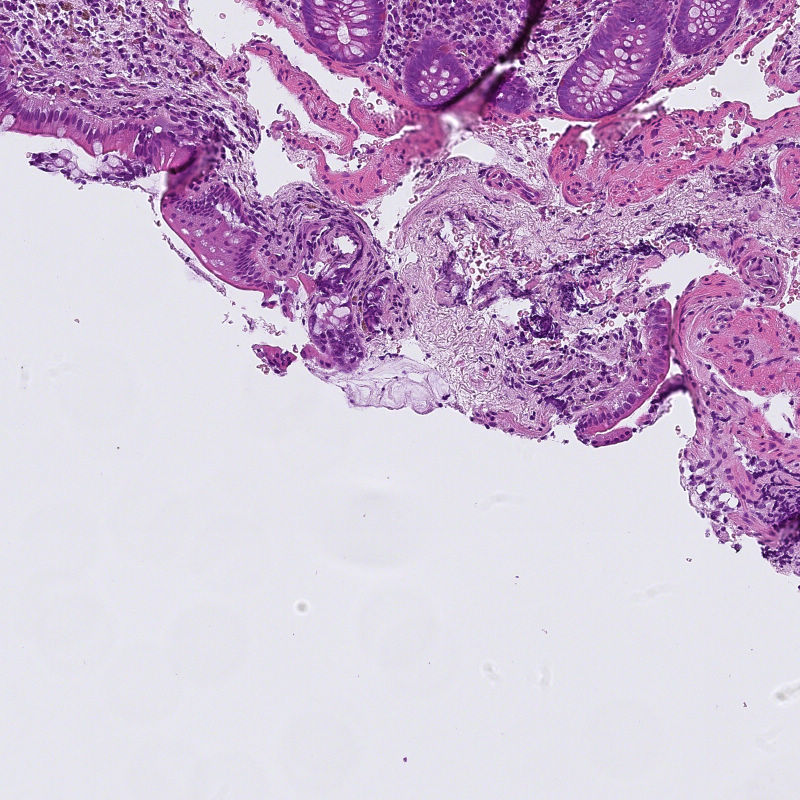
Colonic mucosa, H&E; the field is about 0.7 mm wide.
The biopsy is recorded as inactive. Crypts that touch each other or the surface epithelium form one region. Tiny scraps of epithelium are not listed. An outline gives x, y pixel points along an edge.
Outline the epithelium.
0,44 0,125 11,132 71,141 99,162 88,173 64,148 29,152 30,166 60,173 80,186 96,182 118,187 164,172 163,216 204,267 237,289 260,292 262,307 273,309 279,304 289,319 303,287 309,304 309,341 301,357 325,369 339,366 348,374 362,357 362,343 347,291 352,266 339,268 327,279 301,273 296,280 288,275 280,285 259,258 260,237 236,192 219,182 202,187 191,183 201,151 181,125 164,117 100,121 61,101 30,96 14,82 9,53
301,0 306,33 325,59 355,68 378,57 385,36 387,0
415,44 404,77 407,98 415,108 436,116 472,117 495,112 519,117 531,108 532,90 514,72 505,71 484,87 475,85 447,43 426,38
669,0 615,0 558,88 558,102 569,117 607,121 637,99 664,52
674,47 683,54 698,53 731,27 744,2 755,10 769,0 681,0 672,40
254,348 257,355 264,361 266,369 273,370 278,374 283,373 295,360 291,354 278,347 263,345
386,276 377,278 363,298 362,333 369,341 377,339 382,330 381,318 384,312 382,302 392,287 391,281
665,299 654,304 646,316 647,355 639,363 637,372 607,393 601,403 581,416 575,433 595,448 615,445 632,437 633,428 618,428 617,425 650,398 669,372 674,319 671,304
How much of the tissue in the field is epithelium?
About 20%.